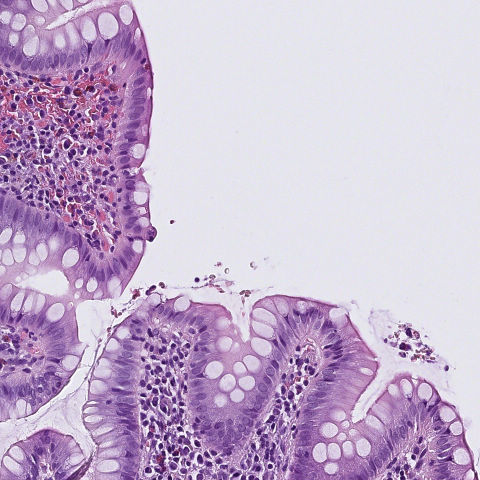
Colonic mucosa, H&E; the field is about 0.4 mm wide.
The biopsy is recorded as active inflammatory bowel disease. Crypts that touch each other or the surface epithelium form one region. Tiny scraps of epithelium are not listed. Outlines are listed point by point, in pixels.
Epithelium:
129,0 0,0 1,64 33,74 105,66 126,89 116,146 124,235 115,252 95,252 74,229 0,193 0,324 30,329 45,348 39,371 0,378 0,423 20,403 34,415 70,382 83,357 74,298 102,301 122,294 156,236 142,166 150,147 154,73; excluding 16,278 28,274 31,270 38,272 59,270 67,279 69,289 63,296 53,296 29,287 23,288 17,284
0,463 0,479 137,479 142,351 152,329 168,326 193,337 188,369 192,426 225,456 240,452 295,347 311,341 320,350 322,364 301,405 288,479 376,479 417,438 430,440 428,479 479,479 461,416 448,416 447,402 421,377 397,375 366,416 352,420 356,404 376,379 379,363 347,314 334,317 334,304 300,295 267,295 257,301 246,340 219,303 189,299 181,308 179,295 142,303 105,343 99,359 106,363 107,373 94,373 88,382 82,418 95,449 87,455 70,435 46,428 13,444
Epithelium makes up about 60% of the tissue, in 2 regions, 2 cut by the border.